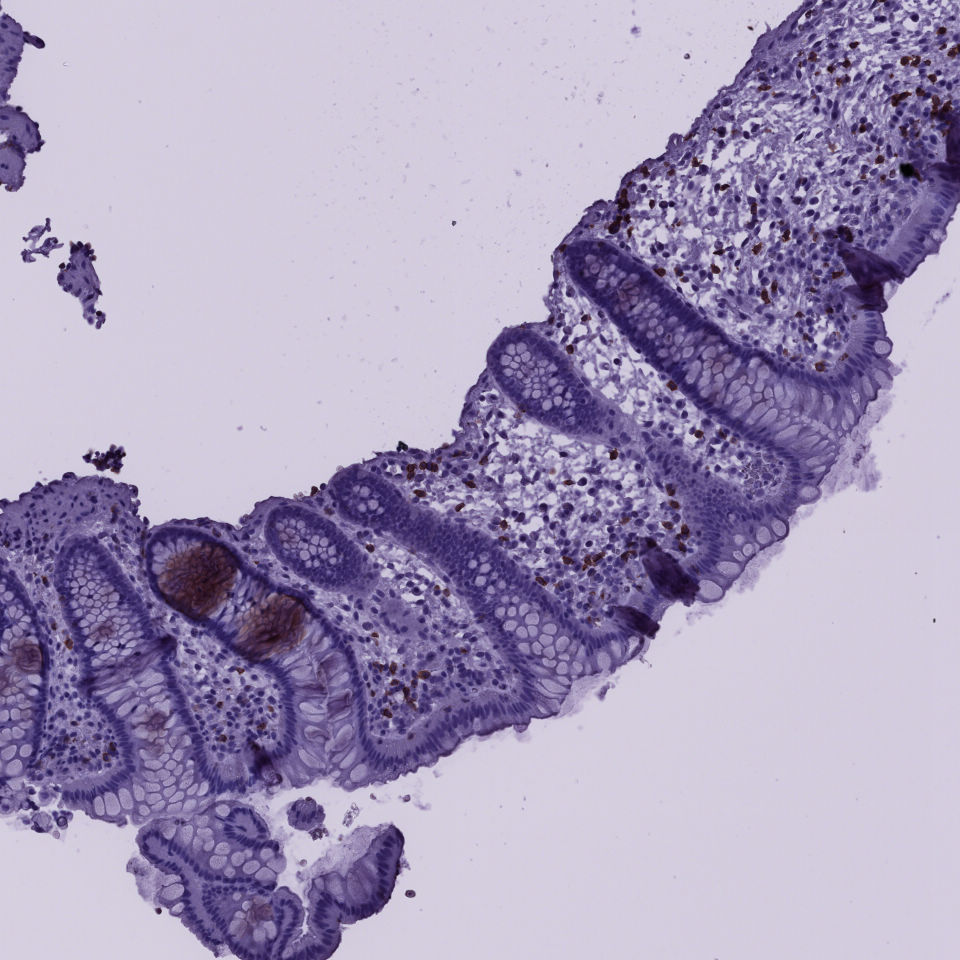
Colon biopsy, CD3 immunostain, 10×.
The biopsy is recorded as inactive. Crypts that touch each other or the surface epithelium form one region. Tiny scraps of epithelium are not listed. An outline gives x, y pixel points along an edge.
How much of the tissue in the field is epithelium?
About 50%.
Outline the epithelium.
959,114 941,136 943,158 925,169 927,185 912,215 882,252 862,257 862,278 845,288 849,340 826,372 792,366 737,342 647,266 603,239 583,238 567,247 570,279 628,343 701,411 783,463 783,479 765,498 748,496 589,388 571,358 543,335 515,327 491,345 489,370 523,415 559,436 612,448 646,465 682,504 696,551 686,559 645,561 644,578 602,626 584,626 482,530 413,503 360,463 343,469 330,483 339,517 387,535 438,571 514,677 504,691 438,707 404,737 380,737 369,725 357,653 304,592 259,571 224,540 194,527 164,525 142,554 154,595 278,688 276,737 218,759 183,688 178,642 156,624 111,552 92,537 74,535 56,558 53,586 78,656 79,690 112,730 120,759 100,775 40,790 28,784 47,717 51,650 23,584 0,567 0,817 55,806 96,822 139,830 138,892 205,947 220,942 239,959 333,957 344,929 378,914 391,899 405,854 402,831 378,826 352,855 314,875 305,907 281,882 288,866 283,844 248,800 319,782 346,793 384,786 437,765 474,739 568,715 576,688 584,691 641,658 669,610 721,603 759,559 786,541 800,511 833,493 839,467 856,463 851,442 872,406 893,387 889,297 949,237 959,207
268,515 266,542 298,576 342,594 366,595 376,585 378,575 365,554 331,521 294,504
310,797 295,801 287,812 290,824 301,831 309,831 325,818 324,809